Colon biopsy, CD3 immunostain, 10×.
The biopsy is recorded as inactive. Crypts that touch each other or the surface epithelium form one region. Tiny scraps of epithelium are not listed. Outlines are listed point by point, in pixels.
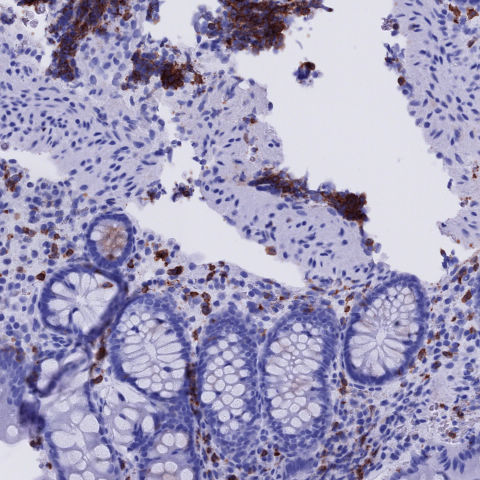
Epithelium:
(0, 348) (0, 440) (44, 441) (49, 466) (39, 479) (202, 479) (197, 408) (235, 460) (262, 420) (292, 449) (316, 445) (331, 419) (338, 324) (325, 309) (300, 307) (267, 334) (258, 359) (248, 324) (230, 308) (210, 320) (194, 361) (177, 305) (129, 291) (120, 268) (135, 229) (126, 216) (104, 212) (85, 234) (96, 264) (60, 269) (40, 296) (44, 325) (71, 344) (33, 357); excluding (99, 424) (99, 430) (97, 432) (85, 432) (83, 434) (86, 448) (85, 450) (76, 445) (68, 448) (61, 448) (53, 440) (54, 434) (58, 431) (69, 433) (73, 429) (78, 428) (82, 420) (87, 415) (93, 415); excluding (100, 339) (106, 340) (107, 359) (114, 380) (127, 385) (129, 390) (143, 398) (142, 401) (129, 401) (118, 391) (115, 402) (106, 400) (100, 405) (95, 402) (91, 391) (91, 378) (94, 370) (94, 349); excluding (84, 274) (88, 274) (96, 281) (98, 289) (117, 288) (116, 293) (107, 303) (97, 322) (86, 332) (73, 320) (74, 313) (80, 310) (80, 305) (75, 301) (74, 297) (81, 288) (81, 280)
(411, 274) (395, 275) (353, 308) (342, 354) (352, 380) (383, 385) (414, 365) (428, 326) (428, 296)
(317, 459) (307, 454) (289, 459) (283, 467) (284, 468) (280, 478) (292, 479) (311, 472) (318, 464)
(479, 434) (466, 445) (427, 445) (384, 479) (479, 479)
Epithelium makes up about 30% of the tissue, in 4 regions, 3 cut by the border.